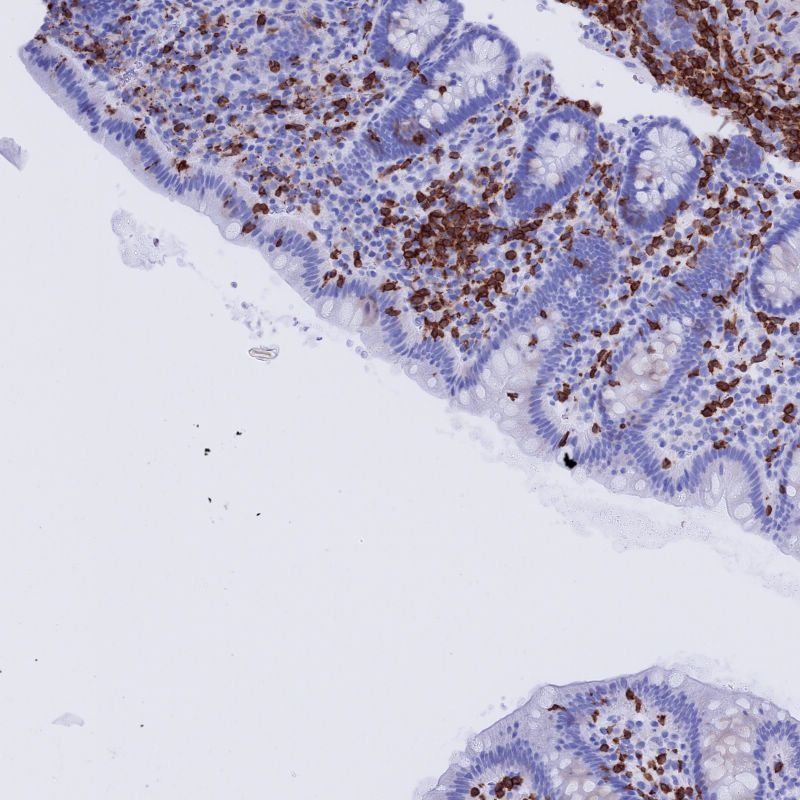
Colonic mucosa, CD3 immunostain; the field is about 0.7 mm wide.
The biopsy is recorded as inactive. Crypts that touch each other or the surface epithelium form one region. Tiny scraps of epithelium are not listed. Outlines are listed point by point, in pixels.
Epithelium:
19,49 26,71 50,99 147,188 208,217 227,242 257,250 320,319 347,327 356,322 361,341 424,391 447,399 451,408 487,415 525,456 581,472 615,494 708,511 723,500 735,522 799,561 799,432 785,454 773,496 758,460 745,448 716,443 678,464 652,438 657,419 702,358 722,318 739,255 735,233 721,228 704,241 609,356 596,389 598,421 579,431 562,421 550,389 582,342 614,274 617,254 604,233 585,230 568,242 476,358 461,365 442,333 420,330 411,322 394,283 337,274 315,232 293,219 272,217 225,172 178,163 144,125 110,103 41,35
72,7 76,11 79,12 86,21 98,22 104,19 115,7 124,0 69,0
513,42 483,26 463,34 337,163 339,176 363,186 378,164 420,153 502,98 520,62
372,56 391,70 417,67 456,31 463,16 458,0 391,0 375,25
593,114 562,109 536,123 506,193 514,214 522,219 545,215 591,176 603,142
677,118 662,117 637,134 619,202 619,214 634,232 673,226 699,187 704,172 701,143
648,6 641,16 641,29 649,44 668,58 681,58 693,52 698,36 695,21 690,14 676,3 656,1
732,138 726,147 726,161 733,172 753,174 761,171 763,156 759,143 748,136 738,135
799,200 759,249 749,277 756,308 773,317 799,314
799,720 750,690 659,664 548,683 470,739 422,799 477,799 486,783 505,775 538,799 643,799 586,733 604,715 628,708 657,716 680,735 697,799 766,799 775,754 799,778
Epithelium makes up about 45% of the tissue, in 10 regions, 6 cut by the border.